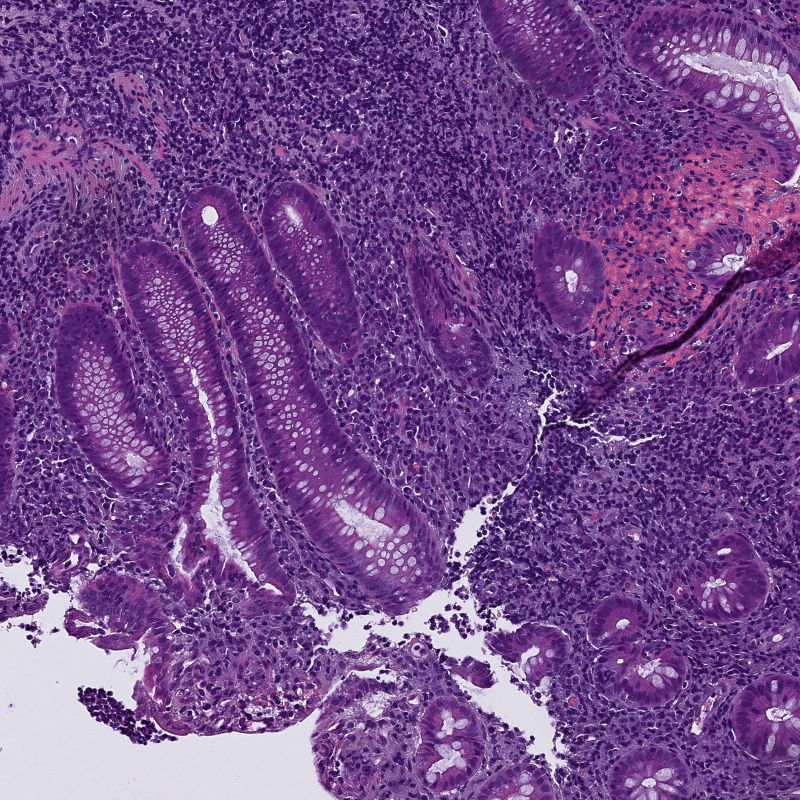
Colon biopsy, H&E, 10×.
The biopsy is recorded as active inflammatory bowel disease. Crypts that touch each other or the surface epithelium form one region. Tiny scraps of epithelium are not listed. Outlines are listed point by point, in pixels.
Epithelium:
478,0 495,45 523,78 560,99 595,90 602,57 567,0
649,12 626,39 625,49 635,67 666,89 749,131 775,162 771,178 781,184 790,181 799,167 799,132 778,93 750,80 701,70 697,60 720,54 788,76 799,92 799,50 731,16 680,8
140,243 122,262 121,284 183,416 191,464 180,511 129,533 123,552 190,609 217,584 248,591 236,606 239,618 278,615 294,602 295,587 247,482 238,409 212,316 186,266 162,245; excluding 214,483 217,485 218,501 222,508 222,521 228,529 230,542 239,552 244,562 254,575 252,578 247,575 232,555 226,553 211,535 207,522 202,515 201,508 208,503 211,497 212,485
198,190 183,207 182,232 243,364 278,490 325,553 386,613 402,615 439,588 440,542 337,425 233,194
284,182 262,213 270,252 325,344 352,355 360,341 358,300 337,229 308,189
413,254 410,257 412,292 435,353 445,370 461,384 479,390 484,388 492,376 494,358 481,333 479,319 450,293 445,281 430,265
551,223 536,238 534,248 539,287 557,323 576,332 591,320 604,299 607,266 592,243
680,260 687,275 702,284 726,291 777,276 790,264 788,259 781,257 770,265 749,270 729,268 726,260 744,257 752,243 752,237 745,227 731,220 711,223 696,237
74,306 57,338 60,410 91,463 122,494 150,492 168,473 170,455 141,407 113,323 93,305
799,309 771,314 749,339 735,366 742,382 763,388 799,374
1,391 0,391 0,513 12,490 12,479 14,474 12,468 12,452 9,442 10,436 14,429 14,416 11,410 11,402 8,397
91,582 80,593 78,606 64,613 65,632 76,639 89,638 97,647 108,651 132,650 141,643 149,655 144,676 132,688 137,705 135,718 153,721 174,736 189,735 192,726 177,712 171,697 170,670 175,649 172,625 159,596 125,575 110,575
491,642 496,656 516,665 534,685 568,671 566,640 551,627 525,625 497,634
612,597 603,603 590,624 590,637 597,655 596,682 608,695 640,707 669,700 681,688 685,676 683,658 661,642 644,640 649,613 641,602 624,596
735,534 713,540 671,575 669,588 677,602 699,617 739,620 767,592 765,572 750,543
395,685 378,677 362,677 353,674 331,697 326,712 330,716 342,714 354,703 377,695 394,693
455,698 436,701 427,710 420,725 421,742 415,759 415,772 427,788 439,793 466,782 476,772 484,754 483,737 475,711
452,664 452,670 475,685 485,689 492,686 493,675 486,663 473,657 467,657 460,662 454,662
553,789 543,770 523,763 500,772 473,799 553,799
611,774 612,799 689,799 688,769 678,755 664,748 650,746 632,752
771,675 743,692 736,706 734,731 750,753 793,763 799,760 799,679
Epithelium makes up about 30% of the tissue, in 21 regions, 7 cut by the border.